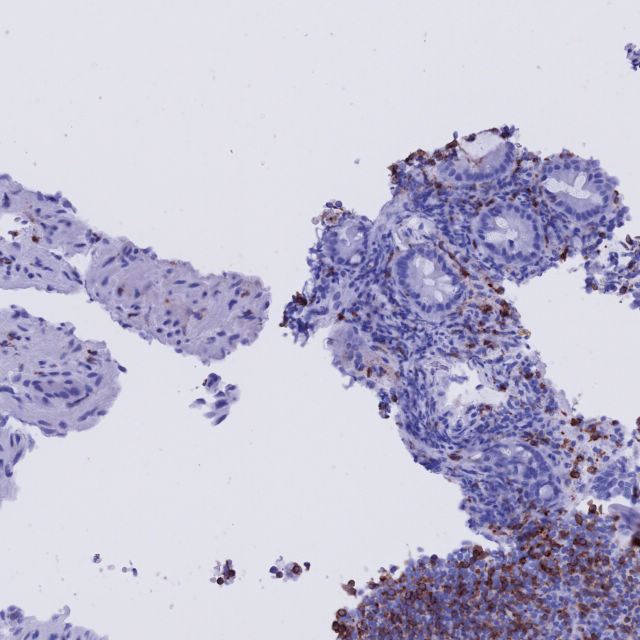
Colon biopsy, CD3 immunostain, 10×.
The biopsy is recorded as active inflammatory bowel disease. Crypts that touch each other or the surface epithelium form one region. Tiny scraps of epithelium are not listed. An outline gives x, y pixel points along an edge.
Epithelium makes up about 10% of the tissue, in 7 regions.
Epithelium:
337,223 327,230 324,238 330,255 339,265 359,268 368,261 372,253 370,230 361,223
420,241 396,262 397,281 419,310 440,316 458,304 467,284 444,256 426,241
434,165 440,181 497,181 517,162 519,152 514,144 503,141 483,155 472,154 467,146 473,137 464,135 441,148
485,211 477,234 491,255 507,263 531,263 544,248 544,238 532,213 513,203 500,203
527,159 529,169 537,174 549,201 573,220 595,219 612,206 612,179 596,161 573,153 546,160 531,156
334,331 329,343 339,365 344,369 361,367 366,357 365,342 350,328 340,328
480,454 480,461 489,465 501,480 507,482 524,499 550,510 557,510 565,504 565,497 552,467 532,447 500,443